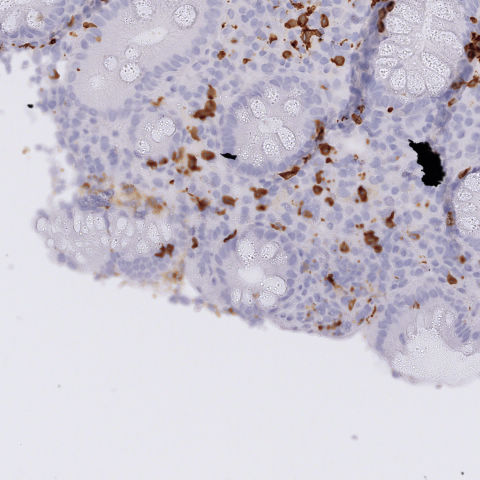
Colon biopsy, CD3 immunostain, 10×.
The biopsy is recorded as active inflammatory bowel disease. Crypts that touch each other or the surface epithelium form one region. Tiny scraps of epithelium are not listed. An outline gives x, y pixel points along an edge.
Epithelium:
0,40 19,47 44,42 63,22 69,0 0,0
227,0 106,2 82,25 65,63 70,104 105,122 127,122 128,153 147,167 182,159 193,144 190,127 175,103 151,93 207,51
314,82 279,73 239,94 219,120 219,153 227,167 257,180 306,167 325,141 331,118
378,0 356,61 370,104 405,117 431,112 459,94 475,70 479,0
37,213 33,229 56,262 71,271 92,267 101,280 156,288 189,242 183,212 163,201 61,204
260,223 233,231 212,258 228,311 252,327 288,308 299,279 300,256 290,237
479,162 466,167 456,175 445,193 441,206 446,236 478,255
435,277 385,305 371,346 391,377 411,385 431,380 425,360 433,341 466,358 479,355 479,317 460,293
Epithelium makes up about 50% of the tissue, in 8 regions, 5 cut by the border.